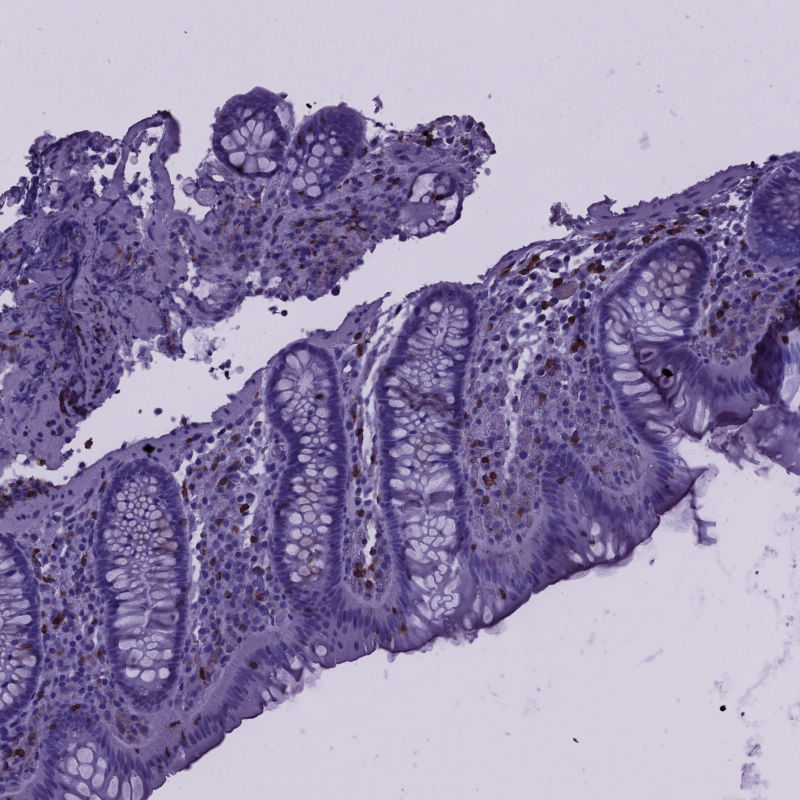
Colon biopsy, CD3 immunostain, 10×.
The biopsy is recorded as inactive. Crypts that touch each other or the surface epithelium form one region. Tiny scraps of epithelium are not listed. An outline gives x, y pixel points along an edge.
Epithelium:
229,100 213,127 217,159 229,172 250,181 281,179 294,204 311,207 324,201 364,149 366,125 354,109 320,110 302,124 288,148 277,96 256,89
799,326 764,338 747,361 706,363 686,345 711,257 689,238 641,256 597,309 602,374 642,445 640,481 617,495 574,454 555,452 543,466 541,508 526,542 496,550 472,534 457,458 478,307 456,284 426,292 373,387 379,500 394,560 391,585 375,604 343,582 349,481 338,372 324,348 290,344 265,379 267,417 288,445 269,551 287,616 243,643 195,714 163,708 179,678 191,554 175,478 149,461 129,462 101,501 93,553 111,673 150,715 150,740 126,746 95,705 65,703 45,730 36,775 0,799 148,799 320,670 378,650 396,655 474,638 554,584 621,565 695,491 701,468 680,452 686,440 740,427 758,454 799,476
799,154 769,178 749,210 750,249 770,263 799,264
0,532 2,725 20,714 34,697 42,670 43,649 36,583 13,540
Epithelium makes up about 40% of the tissue, in 4 regions, 3 cut by the border.